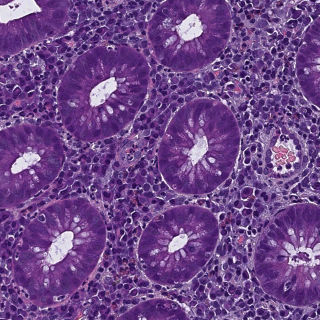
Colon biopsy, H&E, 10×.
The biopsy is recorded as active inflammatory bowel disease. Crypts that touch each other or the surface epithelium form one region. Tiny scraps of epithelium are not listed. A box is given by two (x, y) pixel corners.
Epithelium makes up about 40% of the tissue, in 10 regions, 6 cut by the border.
Epithelium:
(0, 124)-(64, 207)
(0, 0)-(67, 56)
(58, 48)-(149, 140)
(149, 0)-(231, 72)
(158, 100)-(240, 195)
(296, 18)-(319, 107)
(14, 199)-(106, 305)
(139, 206)-(218, 285)
(254, 204)-(319, 306)
(119, 299)-(188, 319)